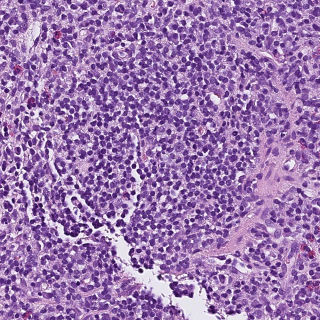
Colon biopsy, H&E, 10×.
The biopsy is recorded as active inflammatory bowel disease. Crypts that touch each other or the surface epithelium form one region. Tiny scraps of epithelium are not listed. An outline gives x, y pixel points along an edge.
There is no epithelium in this field.